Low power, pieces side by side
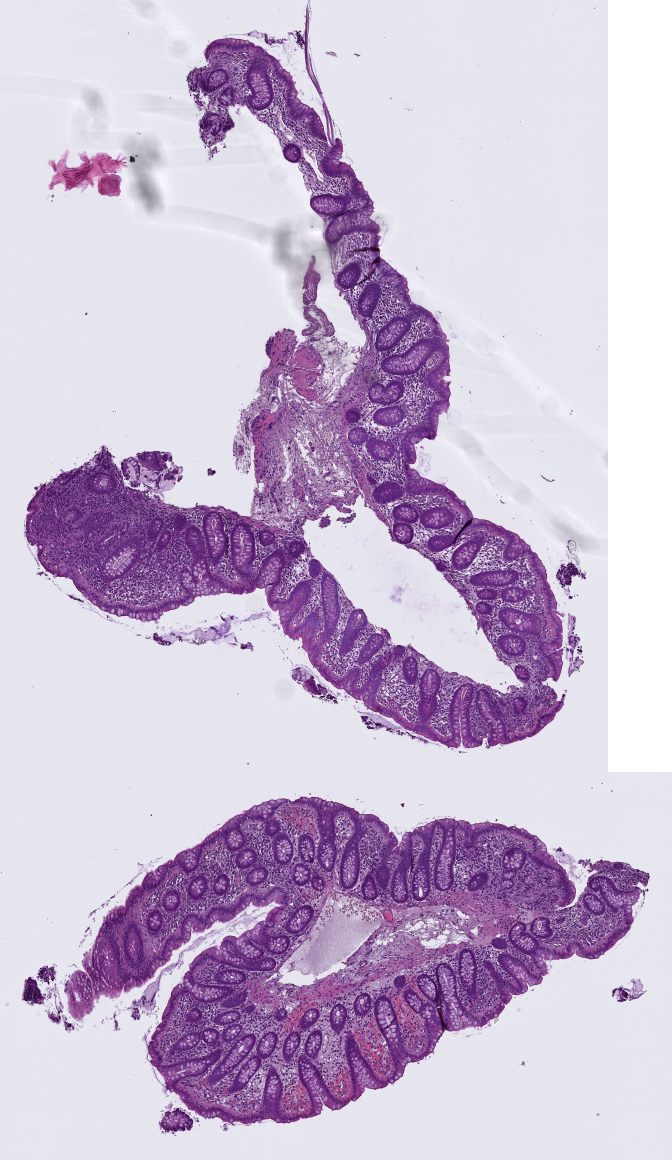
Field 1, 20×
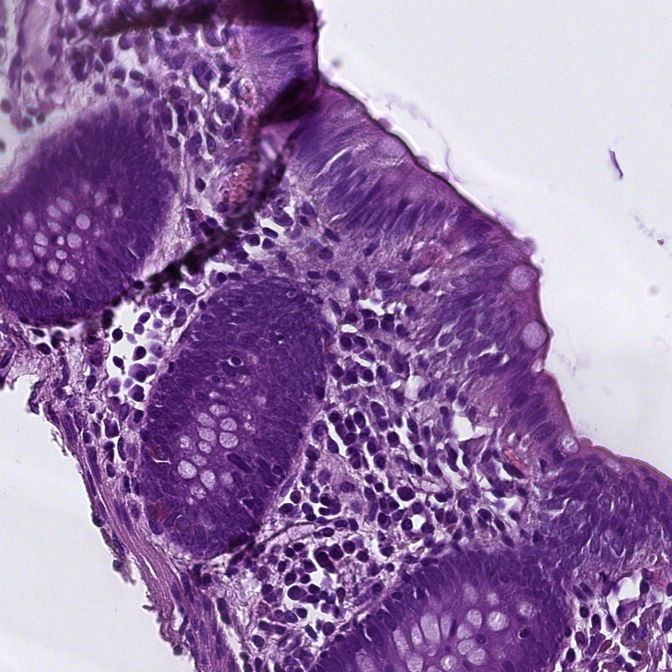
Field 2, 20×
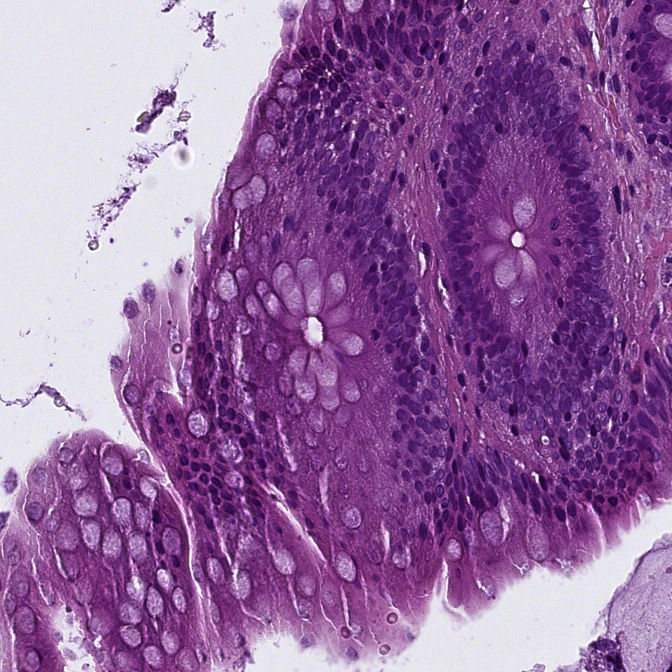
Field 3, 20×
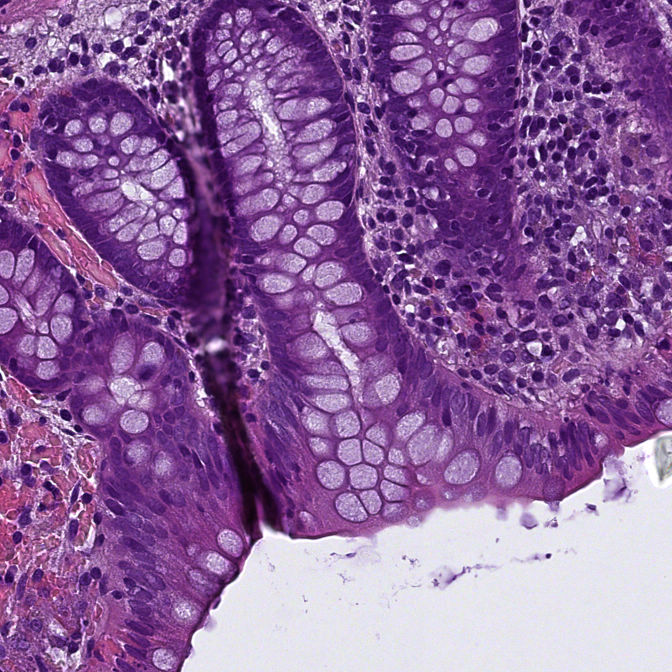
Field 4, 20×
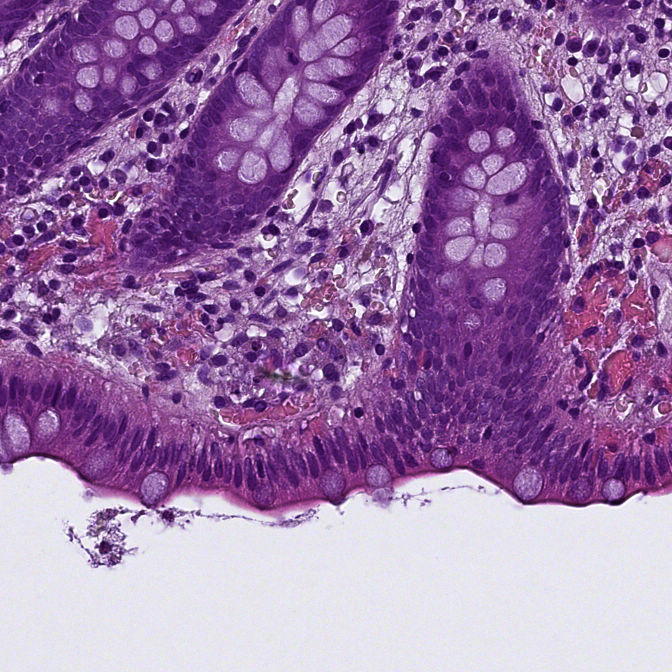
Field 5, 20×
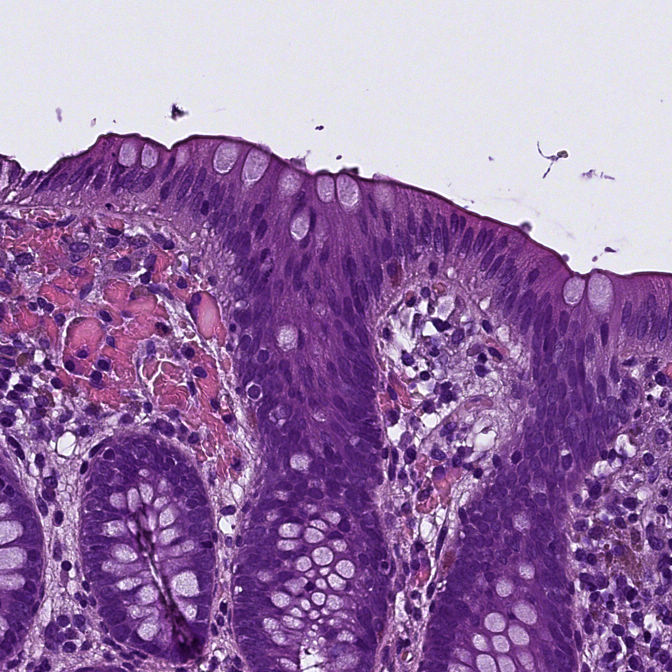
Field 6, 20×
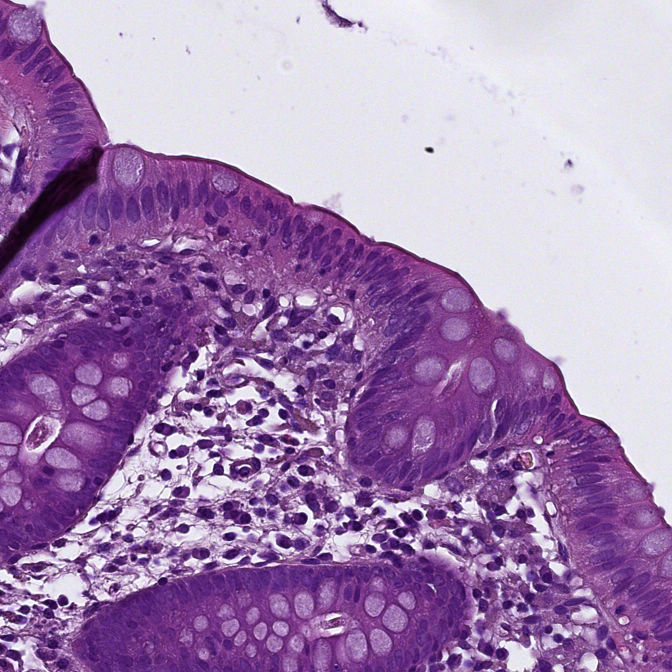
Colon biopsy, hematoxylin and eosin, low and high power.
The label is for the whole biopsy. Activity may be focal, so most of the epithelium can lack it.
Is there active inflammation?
Inactive: the epithelium is free of neutrophils.